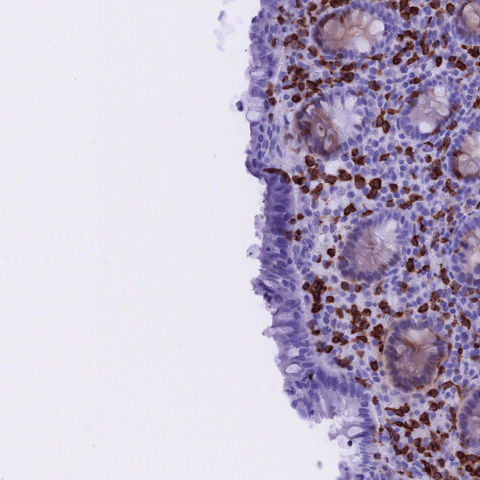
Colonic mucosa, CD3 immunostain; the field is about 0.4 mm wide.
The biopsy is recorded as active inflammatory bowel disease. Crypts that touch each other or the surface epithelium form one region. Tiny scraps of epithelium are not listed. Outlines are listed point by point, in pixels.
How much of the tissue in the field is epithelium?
About 45%.
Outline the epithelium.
259,0 259,10 251,21 248,34 248,86 236,105 249,128 245,167 264,185 258,256 260,269 253,288 271,315 270,329 277,347 283,389 302,419 317,423 323,419 337,422 334,430 327,434 328,439 336,440 341,448 353,452 340,455 336,479 404,479 387,466 379,450 370,395 362,385 331,371 322,363 305,327 298,294 299,278 290,252 295,224 294,193 284,167 287,143 275,118 273,81 281,60 276,18 286,0
360,89 334,89 304,103 293,118 297,137 327,160 358,146 370,133 376,116 375,103
397,20 374,3 353,0 323,16 312,31 312,39 329,57 365,59 392,43 398,32
455,81 437,76 407,96 399,112 398,125 408,137 424,141 444,130 461,104 461,92
479,114 457,134 448,153 449,173 465,183 479,181
464,0 452,21 453,31 459,40 467,44 479,45 479,0
403,213 386,208 353,227 344,240 337,261 342,276 355,282 372,283 381,280 399,265 412,235 411,224
479,214 456,230 449,252 453,274 471,286 479,285
436,313 403,318 390,329 384,344 384,364 392,384 403,392 428,386 445,356 448,336
479,387 464,403 458,418 458,434 467,447 479,447